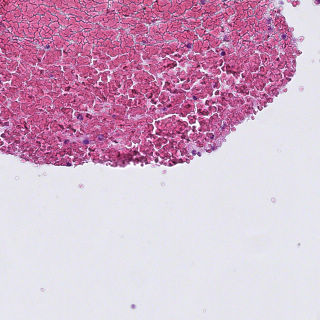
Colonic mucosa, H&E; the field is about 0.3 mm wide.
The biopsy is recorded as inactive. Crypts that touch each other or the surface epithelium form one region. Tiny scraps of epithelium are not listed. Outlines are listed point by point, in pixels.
There is no epithelium in this field.